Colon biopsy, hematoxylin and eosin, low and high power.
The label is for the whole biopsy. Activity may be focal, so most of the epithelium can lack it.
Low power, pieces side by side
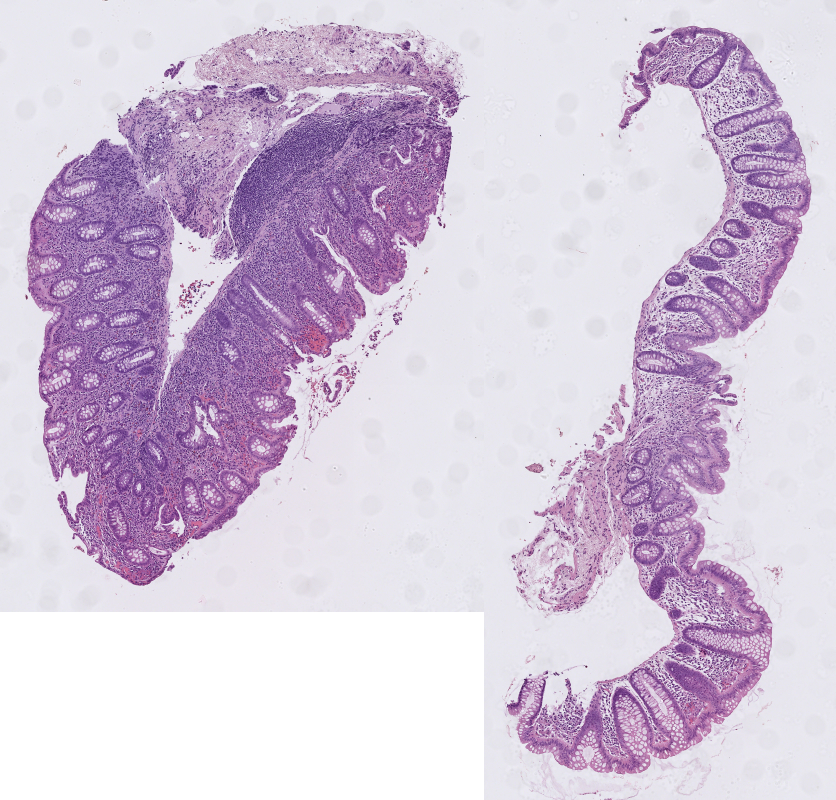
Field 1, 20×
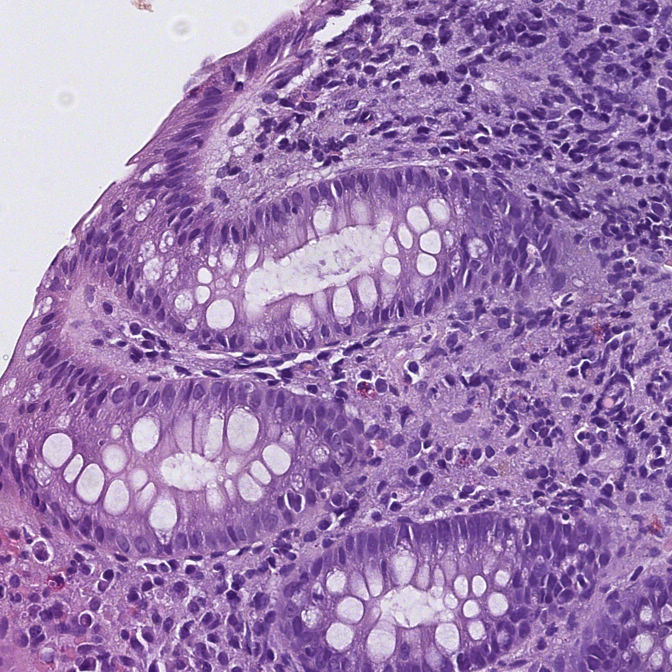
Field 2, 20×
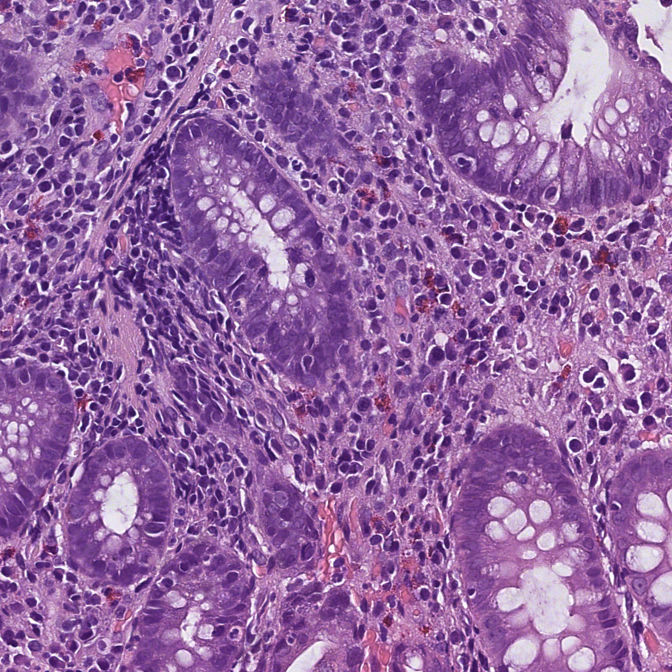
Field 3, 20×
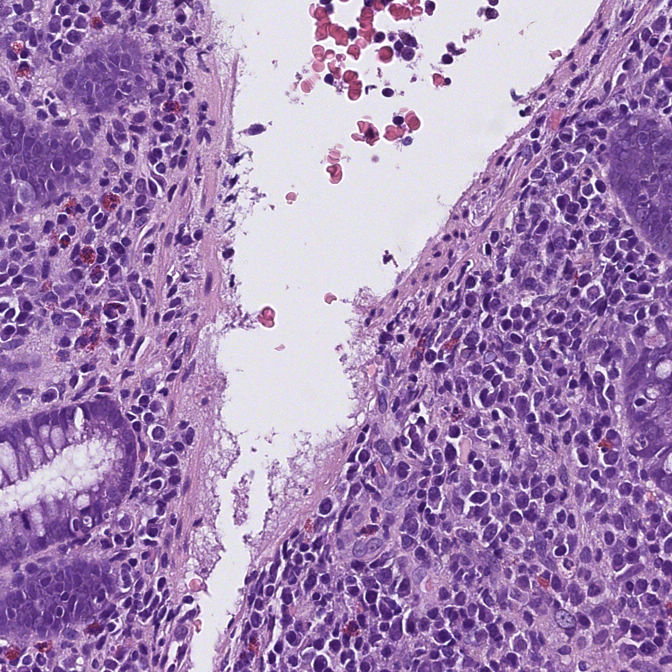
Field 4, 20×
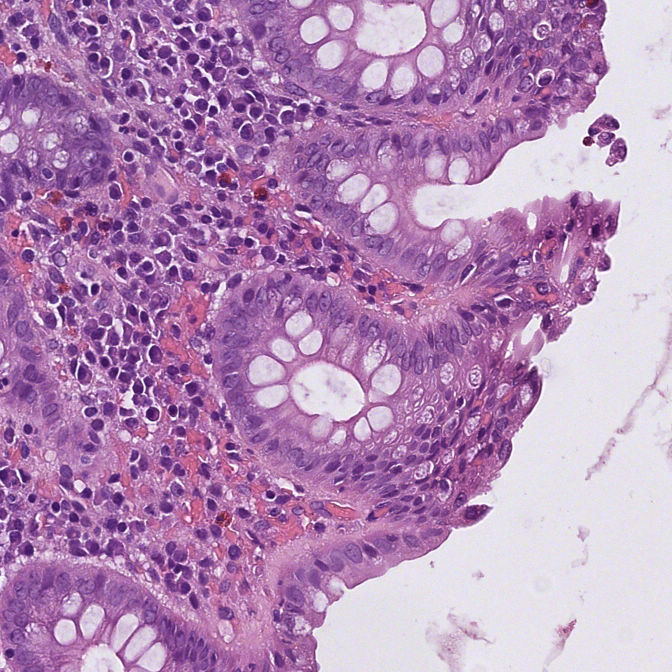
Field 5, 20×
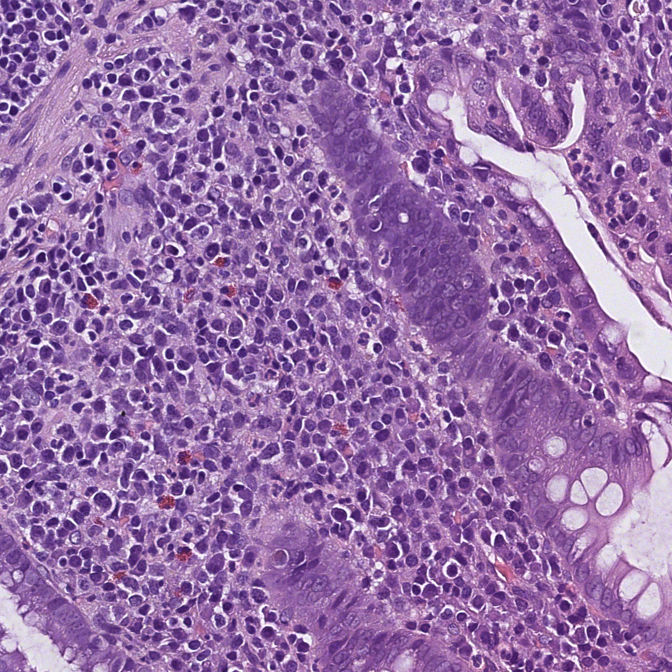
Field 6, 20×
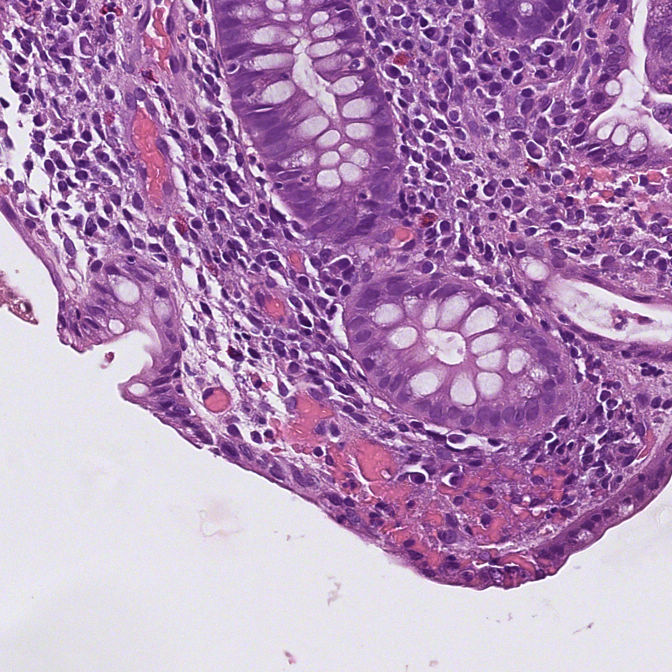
Colonic mucosa with active inflammation (intraepithelial neutrophils), in inflammatory bowel disease.